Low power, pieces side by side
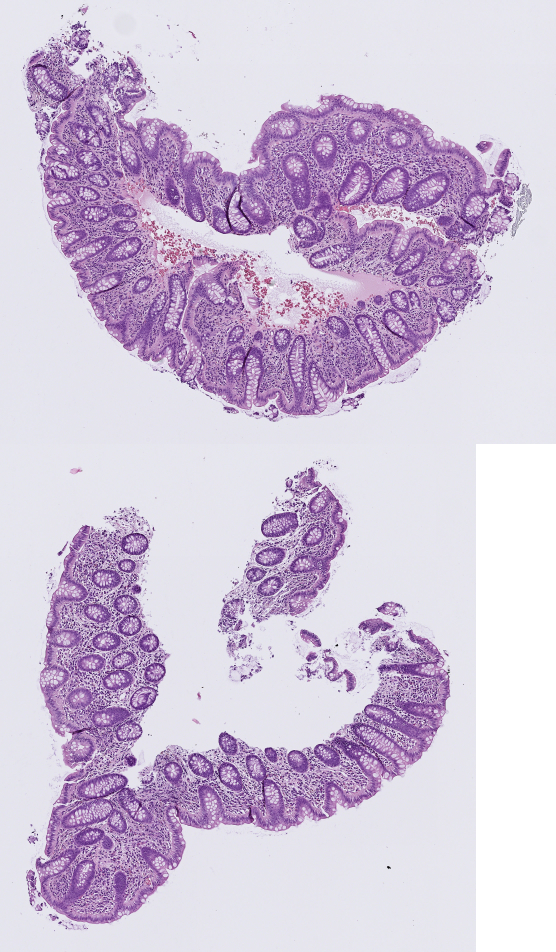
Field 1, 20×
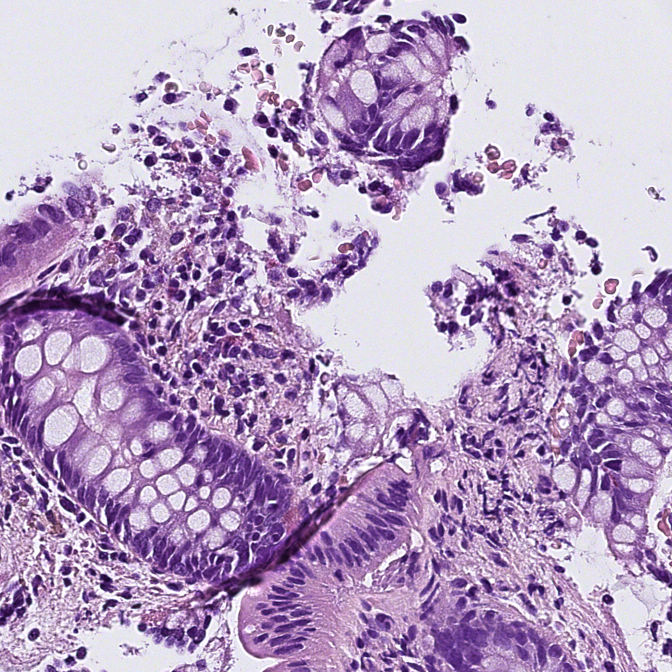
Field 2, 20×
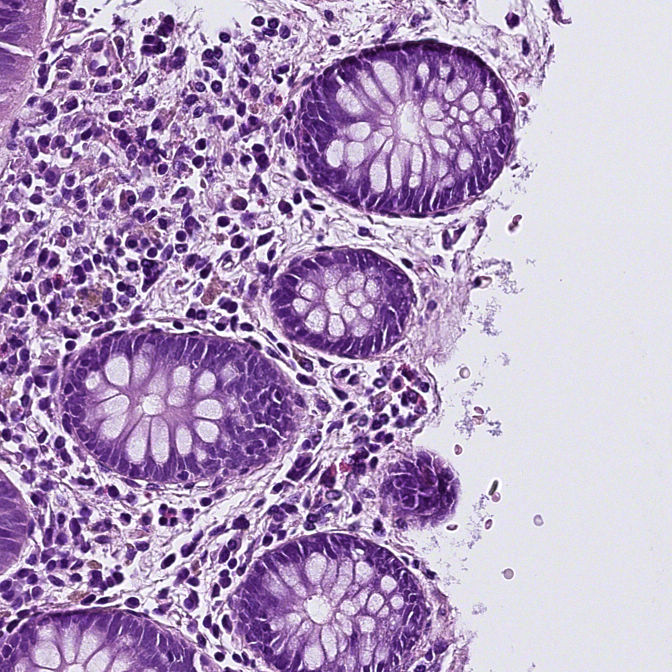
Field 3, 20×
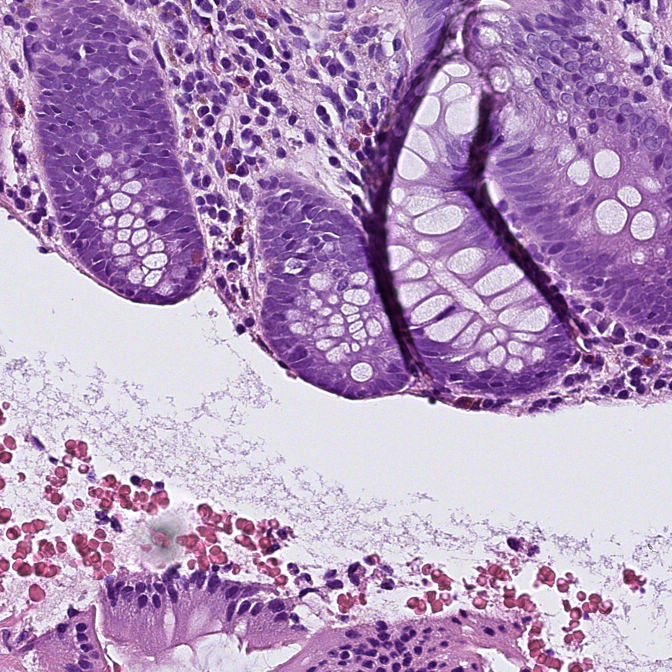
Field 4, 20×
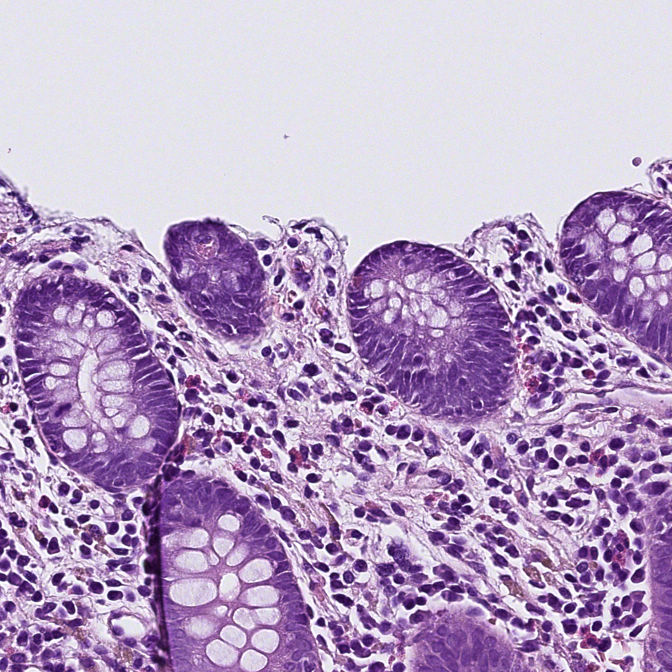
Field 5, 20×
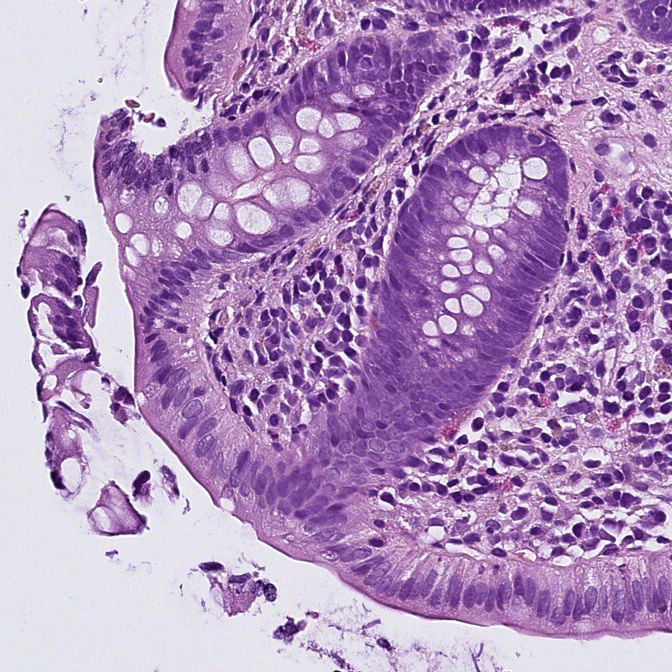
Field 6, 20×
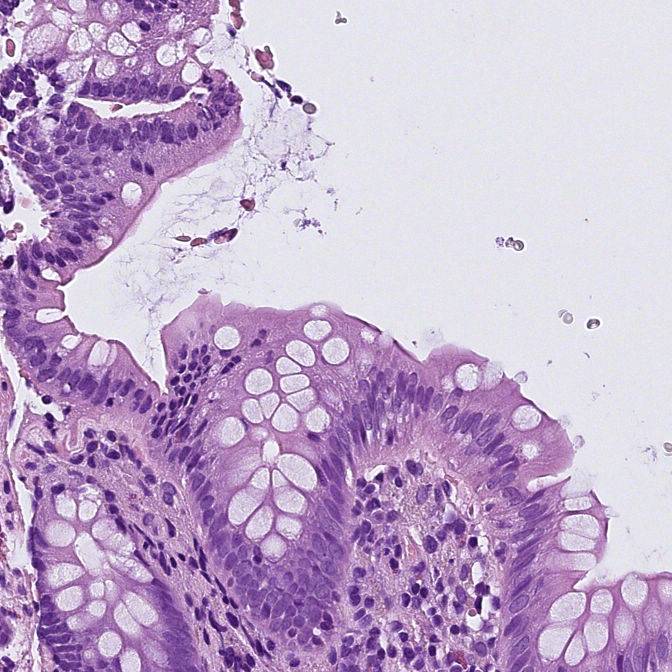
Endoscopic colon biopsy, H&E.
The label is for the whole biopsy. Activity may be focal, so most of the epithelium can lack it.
No active colitis: no neutrophils within the epithelium.